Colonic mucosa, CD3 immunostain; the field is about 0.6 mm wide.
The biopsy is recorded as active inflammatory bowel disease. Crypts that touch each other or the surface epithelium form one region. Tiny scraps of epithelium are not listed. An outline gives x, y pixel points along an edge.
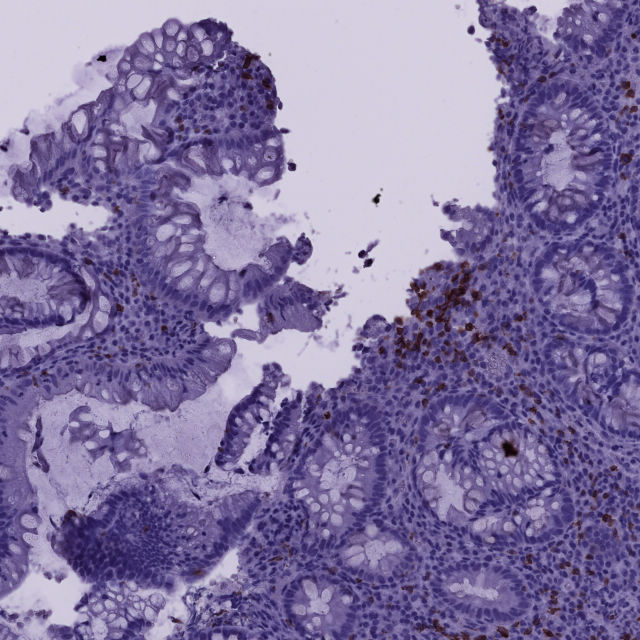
Epithelium:
215,17 190,23 168,20 123,48 111,87 72,110 57,131 34,136 30,164 13,165 7,172 11,195 28,206 44,185 56,183 68,170 103,189 133,183 130,246 134,274 143,287 209,321 255,305 258,328 239,328 229,337 205,336 171,359 125,365 76,358 2,386 0,601 28,576 44,524 28,468 44,411 78,398 59,438 94,462 106,460 123,478 110,478 106,495 90,512 68,514 55,542 59,555 89,585 77,605 75,623 51,624 34,637 0,620 0,639 146,639 163,622 177,594 210,574 239,544 264,495 235,491 210,506 194,502 184,489 187,471 180,464 150,468 149,448 132,424 118,428 100,411 133,404 153,411 176,409 226,374 237,355 236,338 262,344 285,330 314,332 336,300 328,291 306,287 287,274 292,263 303,265 312,254 305,233 294,243 280,236 243,267 208,254 203,218 188,199 197,181 240,176 265,188 280,179 285,161 283,139 272,126 173,147 174,122 191,97 205,90 215,63 232,45 233,29
570,80 544,85 529,99 510,160 515,201 551,235 586,224 613,179 607,122 596,100
630,0 575,0 557,19 554,37 575,53 587,53 601,60 625,25 625,4
99,274 52,250 0,246 1,376 28,373 114,333 117,302
446,205 444,213 460,225 454,230 442,230 441,238 461,257 480,257 486,253 498,235 501,225 499,213 489,206 469,208
552,244 536,259 531,277 534,294 552,321 587,336 606,336 624,327 634,284 619,254 610,245 590,240
638,161 635,165 634,170 630,174 628,186 629,187 629,215 632,227 637,234 637,239 639,244 639,161
262,364 258,385 228,417 217,455 220,463 236,462 264,434 265,444 247,470 252,475 268,475 277,469 281,496 294,503 303,519 298,539 301,551 325,555 368,584 407,579 418,561 416,546 404,532 372,516 387,496 392,471 389,420 378,400 369,397 343,409 305,444 300,429 302,396 293,393 278,400 292,383 291,375 275,360
550,341 542,352 543,363 565,399 610,435 639,441 639,367 609,341 587,343 566,336
431,404 410,461 421,511 492,550 560,536 576,511 545,433 481,394 450,394
187,638 187,639 267,639 257,633 251,633 242,628 232,625 212,625 204,629 196,629
295,578 284,590 282,606 302,639 346,639 360,614 360,599 354,589 327,573
431,581 432,593 442,608 479,622 509,624 531,606 531,595 521,577 498,562 455,560 437,569
579,536 586,554 598,566 614,567 623,563 623,541 605,525 587,526
Epithelium makes up about 55% of the tissue, in 14 regions, 7 cut by the border.